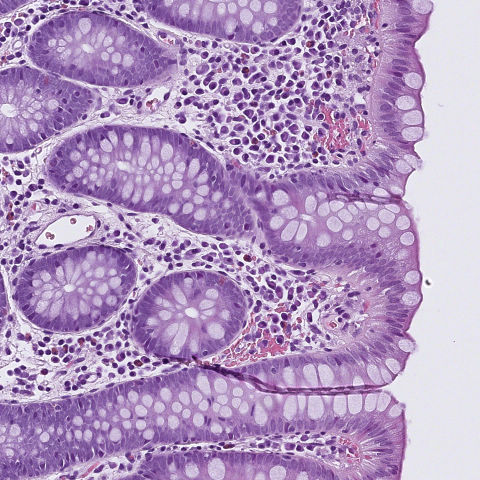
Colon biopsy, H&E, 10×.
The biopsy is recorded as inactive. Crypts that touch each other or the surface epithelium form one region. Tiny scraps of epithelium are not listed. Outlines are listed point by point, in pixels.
Epithelium:
176,57 101,11 55,17 30,41 28,54 37,66 0,72 0,154 34,149 77,123 95,98 81,82 119,89 153,85 175,72
431,0 381,0 383,62 371,95 376,140 351,168 269,181 221,162 182,133 112,123 81,131 51,153 48,178 64,193 160,215 201,235 260,236 289,266 351,280 375,314 333,352 202,365 59,400 0,402 0,479 40,479 155,445 313,432 351,438 357,463 338,469 267,451 193,450 149,457 117,479 401,479 405,413 392,395 383,409 367,409 366,398 404,369 423,299 420,237 403,198 414,171 408,159 418,156 420,141 407,131 425,129 426,74 415,46 428,29
142,0 148,14 166,26 245,44 285,35 303,6 302,0
135,264 117,247 71,248 31,263 20,276 15,300 41,328 62,334 89,330 126,301 137,279
227,277 186,270 158,280 142,296 132,317 138,345 150,355 175,363 194,362 227,347 247,315 242,292
Epithelium makes up about 60% of the tissue, in 5 regions, 3 cut by the border.